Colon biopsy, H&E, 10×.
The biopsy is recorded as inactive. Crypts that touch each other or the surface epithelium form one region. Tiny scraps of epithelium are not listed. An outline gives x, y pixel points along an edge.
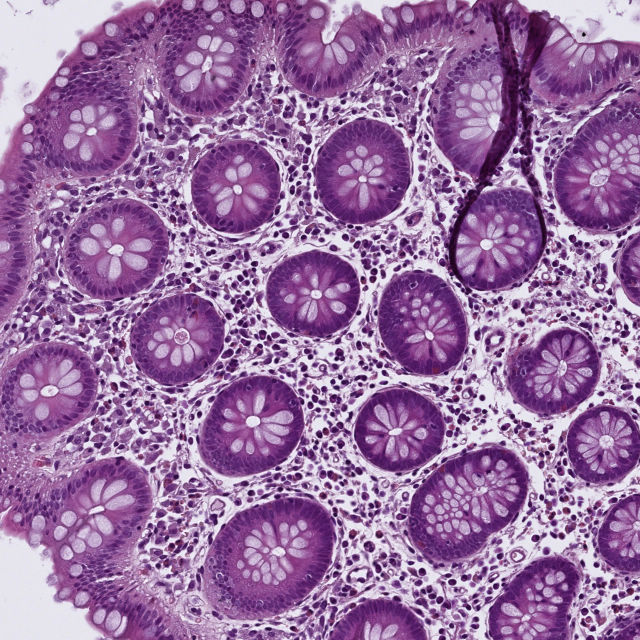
Epithelium makes up about 55% of the tissue, in 19 regions, 7 cut by the border.
Epithelium:
0,329 31,270 42,186 108,174 127,158 138,133 138,78 145,66 156,67 161,89 176,107 208,118 240,98 264,51 275,54 296,89 330,98 360,84 393,53 445,48 435,140 454,166 479,178 493,173 514,141 521,84 558,105 577,106 634,80 638,87 594,116 555,170 563,213 583,229 607,233 639,212 639,43 580,40 555,17 516,0 405,1 384,8 380,17 365,11 349,16 329,41 331,13 319,0 142,2 84,36 13,131 0,164
369,118 339,129 320,150 315,167 316,188 324,206 342,221 354,224 377,221 398,208 413,176 407,148 397,131
136,200 117,199 93,208 68,237 66,273 93,299 136,294 154,281 169,251 166,227
230,140 196,166 192,201 209,225 240,235 273,216 282,183 279,167 265,149 247,140
313,250 286,259 272,273 267,304 283,327 310,337 324,337 348,325 358,307 361,288 351,265 330,253
524,190 489,191 467,201 458,213 446,246 449,267 464,284 480,291 502,290 539,262 547,231 538,202
639,233 623,251 619,264 620,284 627,297 639,306
13,358 0,370 0,529 44,548 55,600 85,609 87,622 107,637 193,639 132,570 154,501 144,470 121,457 56,479 30,469 35,445 91,408 98,382 88,358 58,342
193,294 178,293 163,299 132,329 130,349 146,375 161,384 196,379 223,349 222,318 207,300
284,382 253,376 232,384 217,397 205,420 199,447 211,469 228,477 244,477 268,470 290,456 305,420 298,398
406,272 382,295 378,314 381,337 408,370 428,377 452,369 467,348 470,330 466,315 442,279 421,271
570,328 554,330 534,347 516,350 507,358 506,383 519,403 549,416 585,401 599,381 602,364 597,348
323,507 302,498 282,498 238,513 221,529 205,560 207,601 238,621 277,616 297,605 319,584 332,560 336,533
388,389 363,406 355,424 355,440 372,464 404,472 429,462 441,450 446,427 440,410 425,396
514,453 498,446 464,453 416,492 407,526 425,556 445,562 470,557 518,516 530,480
619,407 591,409 568,432 569,459 585,481 597,485 619,481 639,460 639,427
639,494 622,499 610,510 598,536 603,559 625,574 639,573
428,638 422,622 409,609 395,600 380,598 369,600 346,615 329,639
573,564 562,557 546,557 529,565 489,611 492,639 570,639 571,604 581,580